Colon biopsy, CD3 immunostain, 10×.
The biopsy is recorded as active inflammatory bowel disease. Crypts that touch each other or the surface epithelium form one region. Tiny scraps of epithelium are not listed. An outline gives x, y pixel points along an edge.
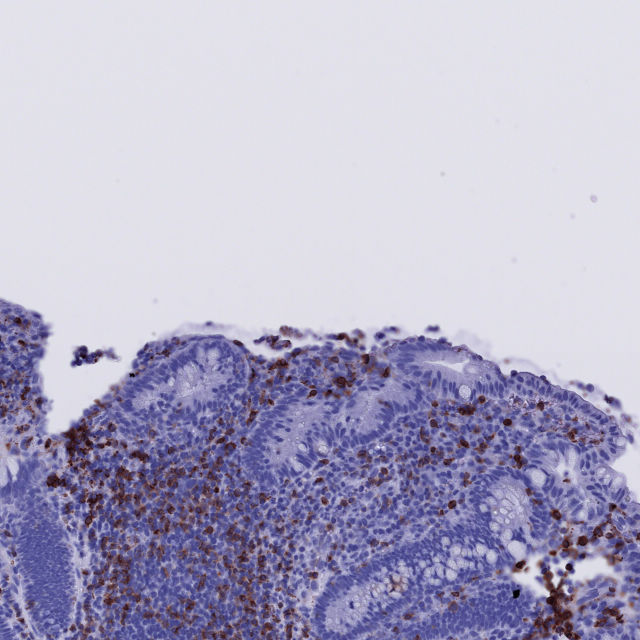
Epithelium:
0,296 0,310 1,311 21,316 27,320 44,320 45,319 45,315 39,310 35,308 26,307 21,303 13,301 3,296
247,361 226,340 201,339 137,371 115,402 148,423 194,421 227,409 244,385
628,434 544,377 506,372 463,344 418,336 386,347 347,400 284,399 248,440 243,462 257,482 281,485 322,459 372,443 401,415 450,402 543,399 556,411 580,413 599,430 601,439 591,447 560,440 534,445 517,466 499,465 479,477 464,519 333,577 312,622 321,639 358,639 447,588 522,568 557,521 592,524 614,504 639,524 638,497 614,467 627,452
15,454 0,466 0,514 19,555 29,615 38,631 58,637 71,621 76,600 73,551 47,483 58,461 51,454
536,596 522,585 492,585 378,639 442,639 468,631 515,627 532,615
639,615 626,618 617,624 601,625 586,639 639,639
Epithelium makes up about 35% of the tissue, in 6 regions, 5 cut by the border.